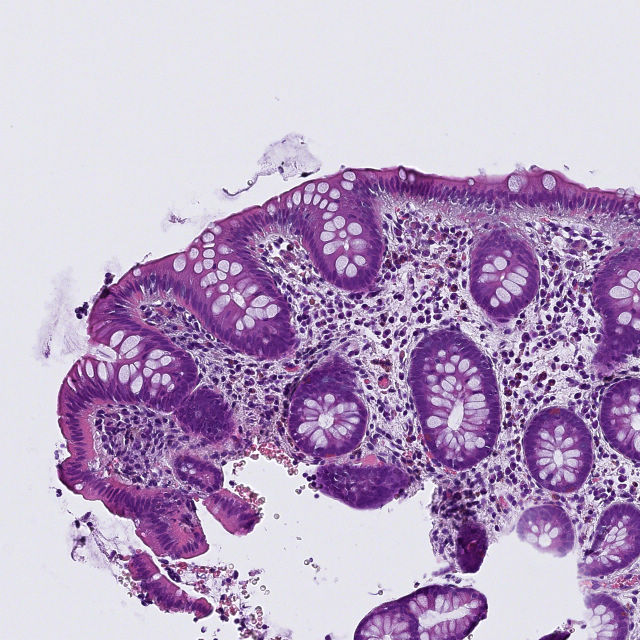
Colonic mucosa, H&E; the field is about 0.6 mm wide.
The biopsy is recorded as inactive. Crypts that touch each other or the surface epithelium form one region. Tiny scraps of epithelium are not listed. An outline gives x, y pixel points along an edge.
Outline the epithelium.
639,195 586,187 553,170 457,178 403,166 348,168 219,220 185,250 137,263 96,299 88,320 90,341 113,348 118,357 86,355 64,379 57,413 68,455 59,477 70,491 130,520 158,557 199,556 209,546 191,498 175,489 130,486 98,466 93,414 100,406 139,404 169,413 215,445 236,427 220,394 205,387 193,391 198,377 193,359 142,321 142,304 177,301 216,338 271,361 296,342 291,306 257,258 257,246 271,235 294,237 326,281 354,292 369,288 379,275 387,202 412,202 462,221 528,211 639,229
495,229 482,236 473,251 469,290 487,315 506,320 533,300 540,271 528,244 506,229
639,248 613,253 594,280 594,304 603,321 594,362 603,369 623,363 639,346
339,356 302,380 288,418 288,431 297,447 317,458 336,458 354,450 367,427 369,416 358,395 357,377 352,366
441,329 417,345 408,384 430,455 460,471 492,453 503,409 489,359 465,334
628,378 604,396 600,425 611,447 639,462 639,378
179,455 173,462 173,469 177,477 189,486 207,494 202,504 229,533 235,535 250,533 259,522 259,516 248,502 224,486 221,470 206,459 189,452
410,482 396,466 378,462 329,465 318,474 318,483 324,493 360,510 383,506 407,488
527,510 517,523 519,539 543,553 559,558 565,556 573,548 576,538 568,515 554,505
548,408 530,422 525,432 525,462 543,488 560,494 573,493 581,488 592,468 593,438 574,411
633,505 618,503 602,514 593,543 579,566 581,572 605,577 629,567 639,557 639,510
132,550 128,557 128,570 146,595 160,608 174,613 193,614 199,619 208,617 213,612 213,607 206,600 188,594 164,574 149,554 140,549
487,600 469,586 422,587 371,611 354,639 464,639 487,616
475,522 465,524 462,527 456,543 456,556 459,564 468,573 478,570 489,543 484,528
588,596 584,605 590,617 597,619 598,622 595,626 595,635 587,639 627,639 630,620 621,603 605,593 594,593
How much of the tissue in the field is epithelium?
About 50%.